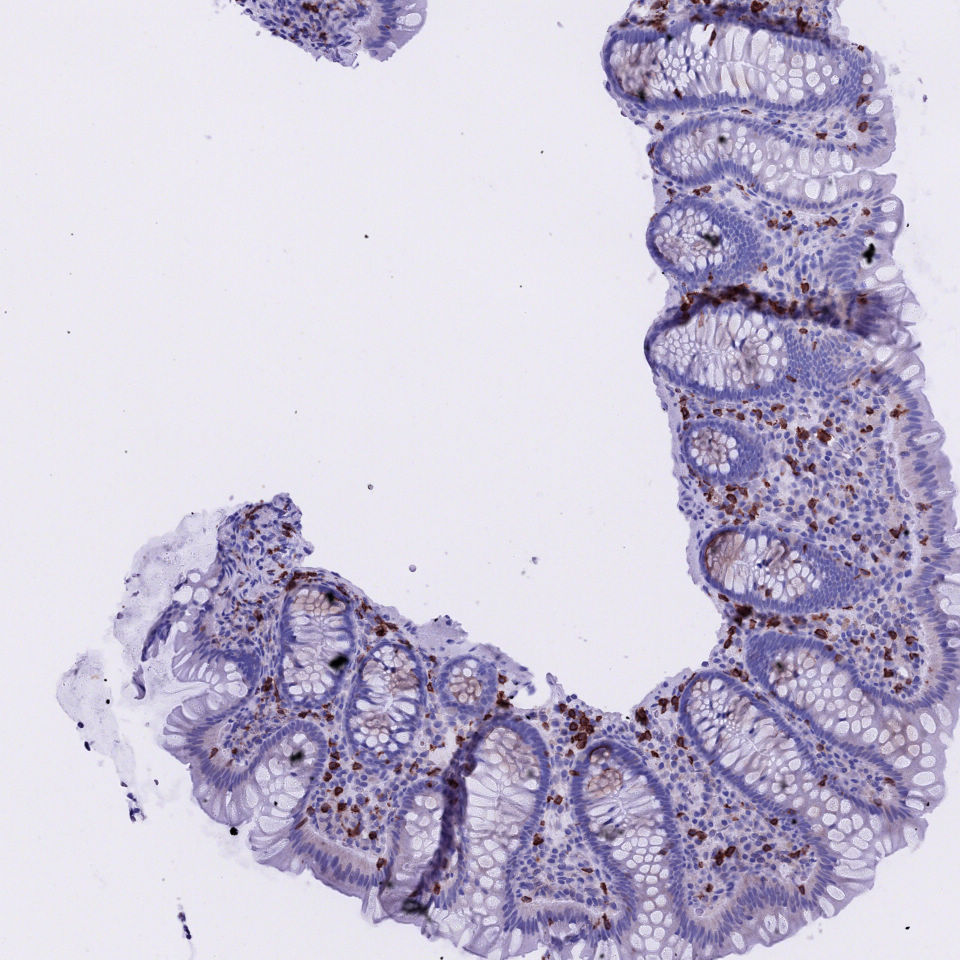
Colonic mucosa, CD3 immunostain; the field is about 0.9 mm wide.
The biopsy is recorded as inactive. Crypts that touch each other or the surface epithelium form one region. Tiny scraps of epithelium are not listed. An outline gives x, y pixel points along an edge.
Epithelium:
864,47 814,29 696,11 671,26 615,32 602,64 617,96 648,111 733,105 786,114 838,111 855,130 853,142 819,141 743,116 688,120 653,144 654,166 681,186 735,179 800,212 854,202 862,212 823,267 845,313 839,333 808,338 762,304 707,296 657,321 643,351 655,373 713,401 773,399 846,384 872,385 888,397 900,470 923,528 919,566 905,590 929,645 923,691 903,700 868,684 832,646 782,632 753,636 746,663 771,697 819,738 884,774 892,798 881,802 852,793 757,693 725,671 707,670 682,687 679,720 728,784 760,811 791,825 812,849 817,866 806,884 750,877 718,912 696,915 670,793 636,754 602,741 578,759 570,800 576,823 612,880 618,909 594,914 578,905 524,904 515,883 544,816 552,768 543,735 509,712 473,736 453,787 424,780 407,790 392,820 386,857 370,862 323,840 308,825 306,806 328,755 326,736 316,725 294,721 277,730 246,766 234,765 218,747 221,726 253,698 261,672 253,654 216,643 214,614 231,573 218,544 208,566 193,568 173,587 141,659 157,655 174,622 186,623 173,643 175,652 185,648 172,658 172,674 179,682 209,687 171,711 162,745 187,766 192,793 210,819 233,829 254,823 247,839 258,864 297,875 307,870 359,899 374,924 413,924 482,958 511,959 541,947 545,959 572,959 581,945 581,959 720,959 756,945 768,948 837,914 872,887 883,858 907,845 910,834 924,835 923,815 946,792 942,738 953,737 959,719 957,487 942,450 945,433 923,392 920,346 904,318 916,296 900,271 889,279 876,275 895,264 904,204 892,192 896,177 874,170 895,148 892,96 884,92 883,61
364,48 378,61 391,57 421,30 426,20 427,0 362,0 369,2 372,8 371,20 363,34
648,225 646,243 653,260 689,287 719,286 758,275 771,253 769,241 752,221 694,197 670,202
685,426 680,436 682,454 692,474 708,482 728,484 754,478 768,461 761,439 729,421 705,419
307,582 285,591 276,673 284,697 296,707 312,709 330,702 342,688 356,651 356,627 349,596 328,584
389,639 375,643 359,661 343,716 351,752 383,770 411,750 426,703 420,658 410,645
699,551 706,581 749,607 808,615 854,603 862,589 853,567 769,527 731,525 712,532
466,653 452,659 441,670 437,692 440,702 449,711 476,717 488,713 495,703 499,676 487,661 474,653
Epithelium makes up about 60% of the tissue, in 8 regions, 2 cut by the border.